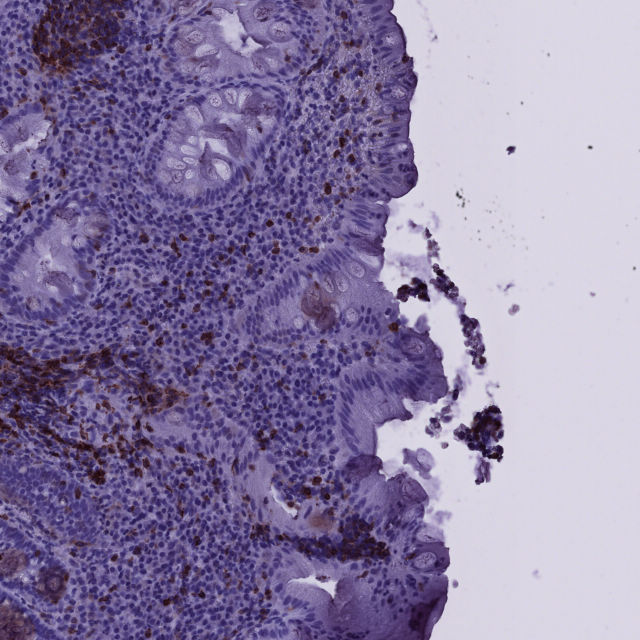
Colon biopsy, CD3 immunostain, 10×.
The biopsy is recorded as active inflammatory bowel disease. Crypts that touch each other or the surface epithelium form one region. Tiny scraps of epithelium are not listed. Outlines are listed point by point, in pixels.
Epithelium makes up about 35% of the tissue, in 7 regions, 7 cut by the border.
Epithelium:
40,102 14,112 0,110 0,236 30,198 37,179 37,157 50,145 53,121
320,0 168,0 181,20 164,49 165,70 202,93 171,111 147,151 142,177 160,202 224,206 259,168 285,114 275,82 297,73 324,39
394,0 353,0 385,77 372,98 367,175 337,243 295,264 229,325 244,340 276,347 343,334 370,341 373,365 350,369 337,383 338,433 348,458 341,481 353,512 374,523 370,535 391,556 369,564 308,556 286,540 260,569 275,602 295,618 239,639 429,639 447,600 447,552 425,520 430,496 403,472 388,478 376,453 379,429 411,415 406,399 432,403 447,388 429,332 408,325 398,297 380,278 392,205 418,177 410,140 418,77
95,193 75,193 54,206 0,265 0,303 8,314 52,323 88,300 96,286 96,255 113,238 111,212
0,465 0,486 9,502 26,507 71,543 99,540 100,510 84,486 49,468 14,461
0,589 0,639 63,639 13,596
0,521 0,582 42,603 59,601 67,584 64,565 19,530